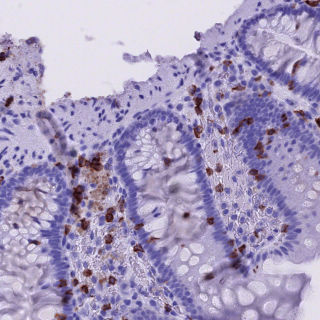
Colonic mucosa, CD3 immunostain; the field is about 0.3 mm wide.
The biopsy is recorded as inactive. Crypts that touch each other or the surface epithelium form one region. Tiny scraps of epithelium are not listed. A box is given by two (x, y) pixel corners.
Epithelium:
(115, 93)-(319, 319)
(237, 4)-(319, 107)
(0, 163)-(76, 319)
Epithelium makes up about 55% of the tissue, in 3 regions, 3 cut by the border.